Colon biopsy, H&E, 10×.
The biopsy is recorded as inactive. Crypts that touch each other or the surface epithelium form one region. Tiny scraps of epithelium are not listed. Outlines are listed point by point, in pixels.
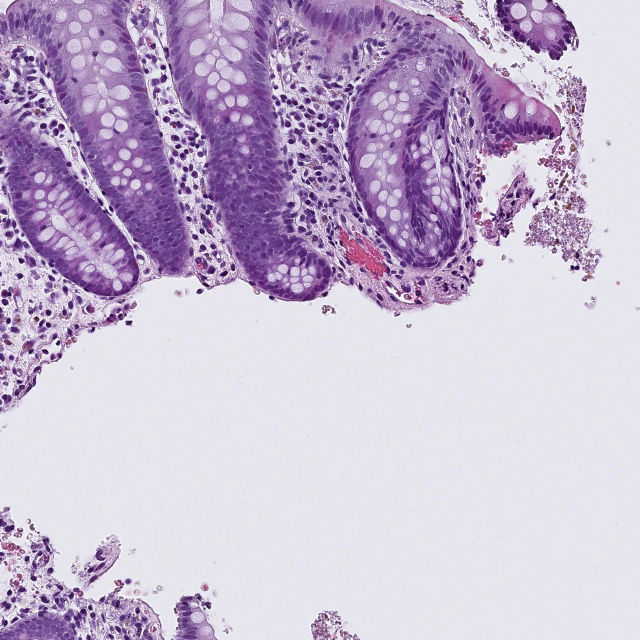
Epithelium makes up about 55% of the tissue, in 5 regions, 5 cut by the border.
Epithelium:
4,120 0,143 8,161 12,208 34,249 88,292 110,299 132,292 141,270 127,238 90,196 59,148 29,122
0,10 0,49 25,41 47,57 56,96 98,186 172,277 188,263 190,236 129,29 136,3 158,8 175,89 210,145 208,188 233,251 254,283 288,302 316,299 333,272 294,234 288,211 290,178 280,155 270,63 281,13 310,32 309,60 325,71 348,63 369,36 391,43 388,57 357,89 345,147 372,224 408,268 442,266 463,233 449,114 454,86 469,93 476,118 468,125 491,157 563,131 552,109 497,74 462,36 388,0 223,0 215,21 210,0 16,0
497,2 497,17 503,28 514,39 536,53 546,53 554,60 558,59 567,49 574,33 574,27 563,9 555,1 499,0
74,631 56,615 40,613 2,632 0,639 76,639
198,594 185,596 177,606 177,626 172,639 217,639 203,611 203,604